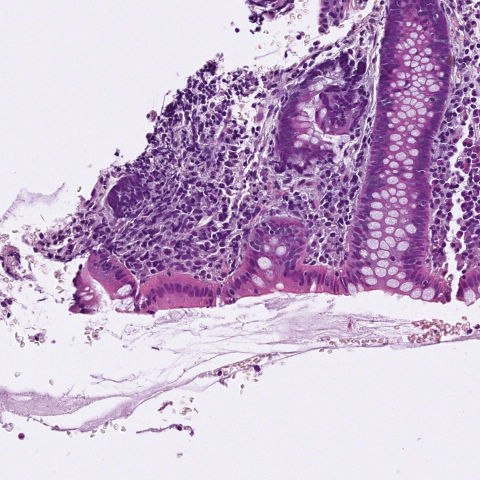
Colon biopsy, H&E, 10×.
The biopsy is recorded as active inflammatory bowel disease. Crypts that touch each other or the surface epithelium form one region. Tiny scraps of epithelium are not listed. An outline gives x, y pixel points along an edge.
Epithelium:
438,0 390,0 369,162 341,268 306,264 302,223 274,217 253,231 242,265 223,282 169,273 139,284 107,251 93,250 71,280 70,313 98,311 96,282 119,301 117,312 145,315 222,307 275,292 299,297 381,290 450,302 451,285 428,265 432,148 453,73 450,28
248,19 250,22 260,26 266,19 272,20 280,15 288,14 293,8 295,0 246,0 251,11
348,51 314,67 281,111 276,149 291,171 304,172 331,156 330,138 354,128 369,103 366,64
318,32 325,34 331,26 339,25 352,12 363,9 368,0 319,0
138,175 121,179 110,191 106,200 115,216 120,218 129,214 147,195 148,188
479,268 472,270 461,278 455,293 455,298 458,301 469,306 479,298
Epithelium makes up about 35% of the tissue, in 6 regions, 4 cut by the border.